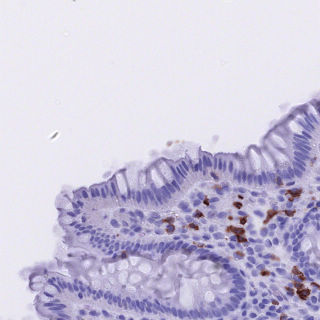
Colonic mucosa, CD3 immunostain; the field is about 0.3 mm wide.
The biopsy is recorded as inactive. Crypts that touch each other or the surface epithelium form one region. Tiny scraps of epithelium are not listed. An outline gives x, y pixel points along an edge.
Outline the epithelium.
319,96 293,107 243,151 182,146 143,167 126,166 88,186 64,189 55,200 61,246 51,260 28,270 33,319 73,319 75,305 86,302 177,319 217,319 235,311 247,286 228,258 182,240 124,237 110,227 108,212 117,207 159,212 211,180 254,189 300,182 317,160
319,211 308,213 290,225 284,237 284,247 291,260 300,269 319,279
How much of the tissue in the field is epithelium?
About 60%.